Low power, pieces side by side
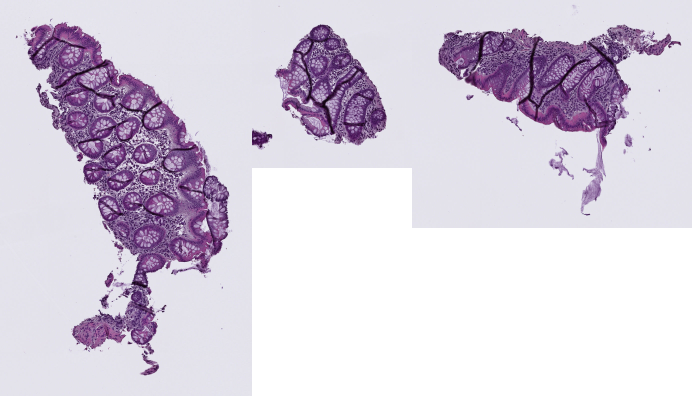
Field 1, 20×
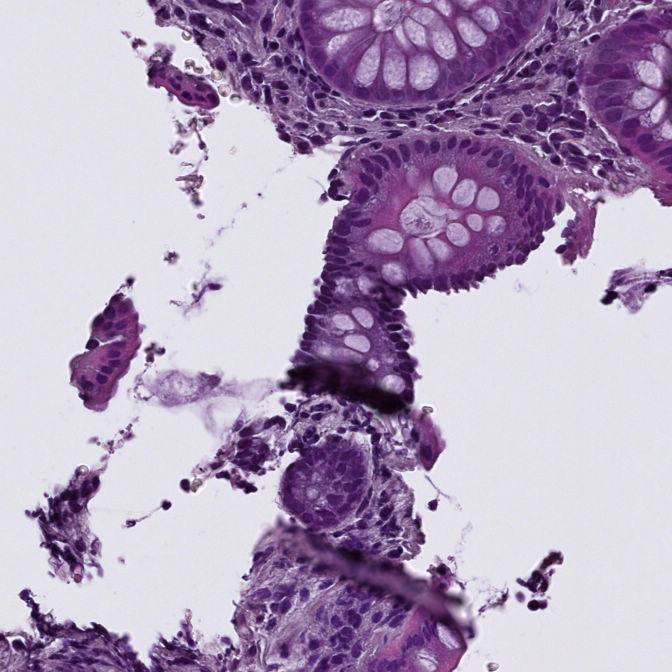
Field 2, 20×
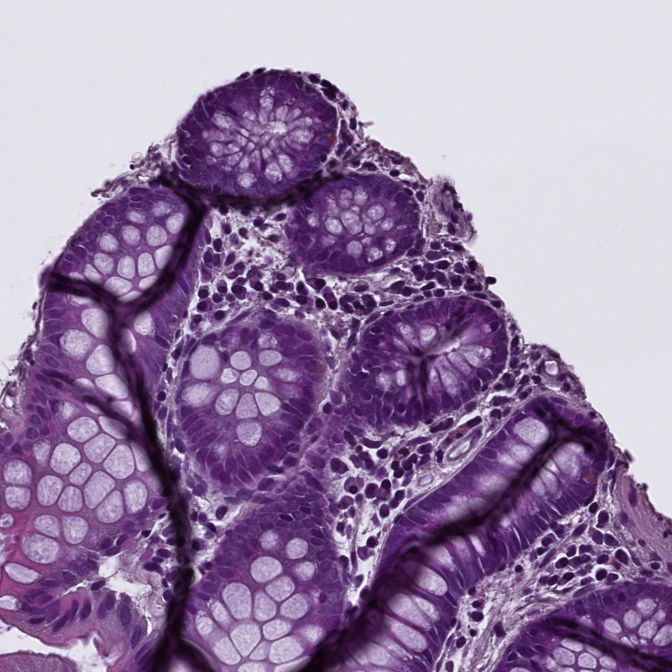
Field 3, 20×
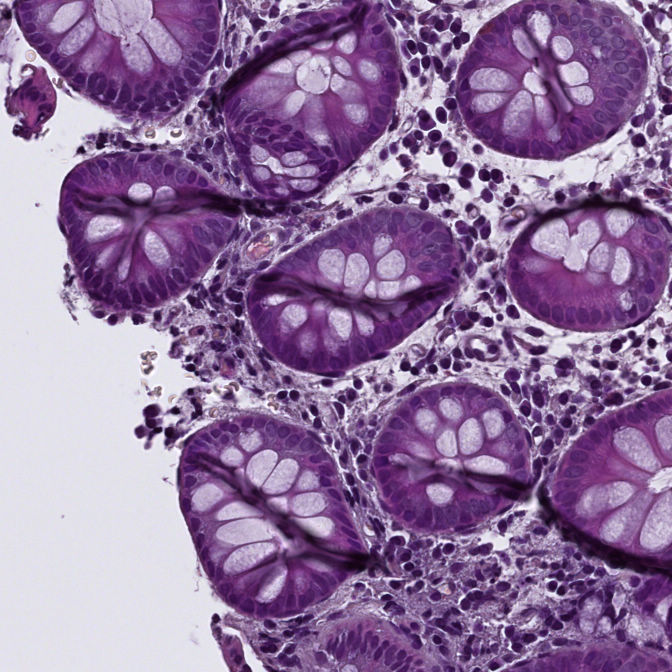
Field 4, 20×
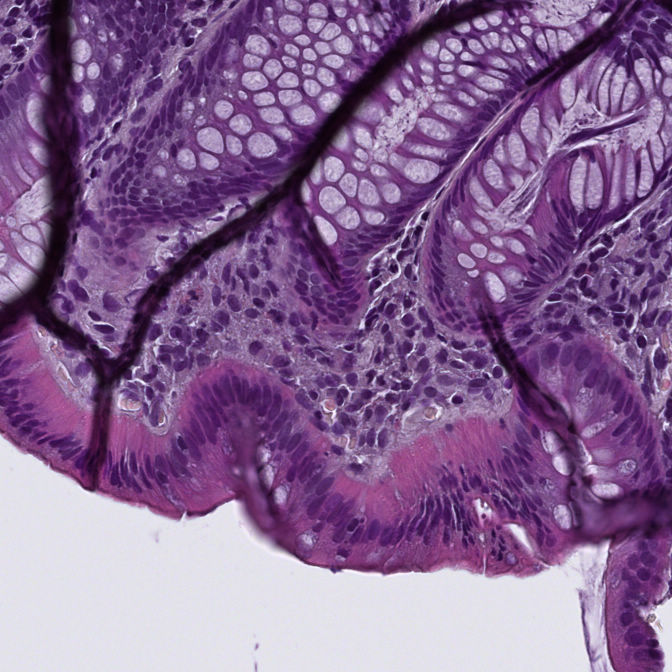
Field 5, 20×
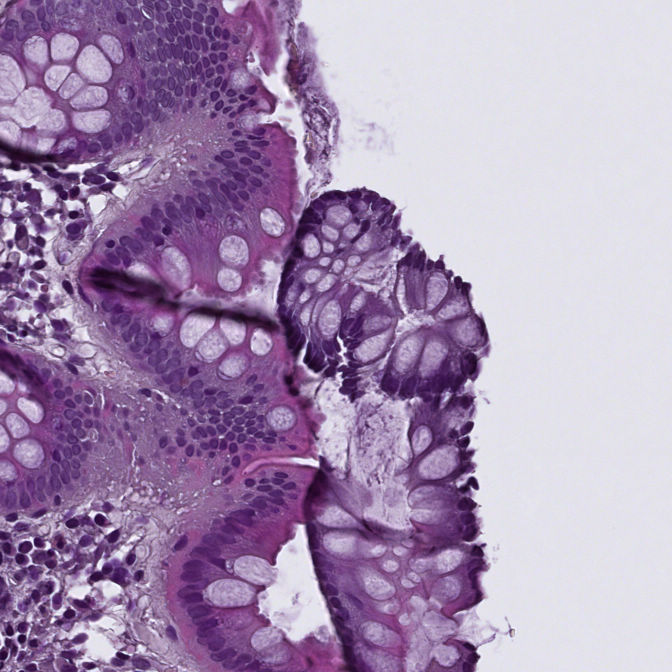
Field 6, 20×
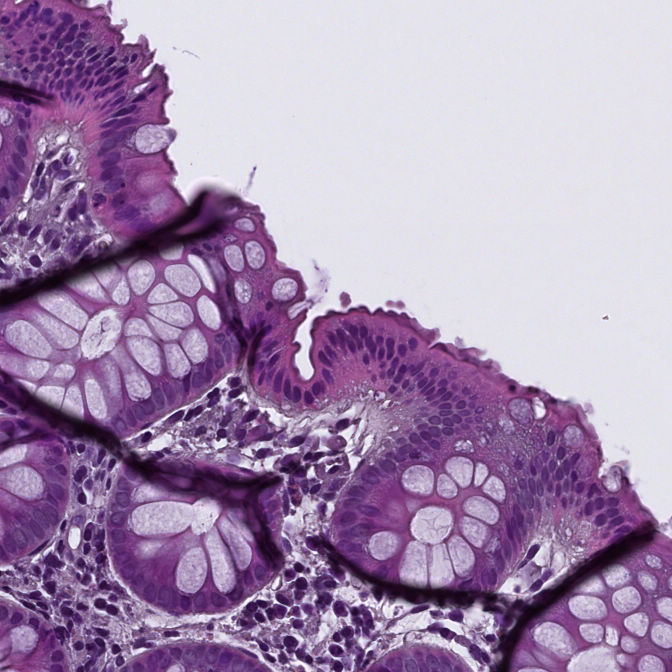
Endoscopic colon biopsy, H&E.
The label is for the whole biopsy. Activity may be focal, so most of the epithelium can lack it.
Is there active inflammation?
Inactive: the epithelium is free of neutrophils.